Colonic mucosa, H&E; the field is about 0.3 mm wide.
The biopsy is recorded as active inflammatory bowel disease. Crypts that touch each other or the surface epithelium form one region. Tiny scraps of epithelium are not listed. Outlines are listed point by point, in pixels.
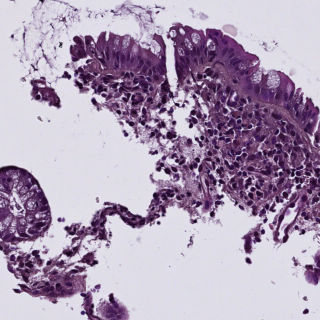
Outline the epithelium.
73,38 69,51 74,62 91,59 108,71 134,73 153,84 168,73 170,45 180,81 204,68 220,69 246,95 282,110 319,144 319,108 285,73 264,68 255,55 217,29 178,24 164,36 154,35 149,42 115,33 102,33 96,38 78,34
5,166 0,169 0,244 34,241 52,222 49,202 30,172
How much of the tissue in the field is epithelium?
About 25%.